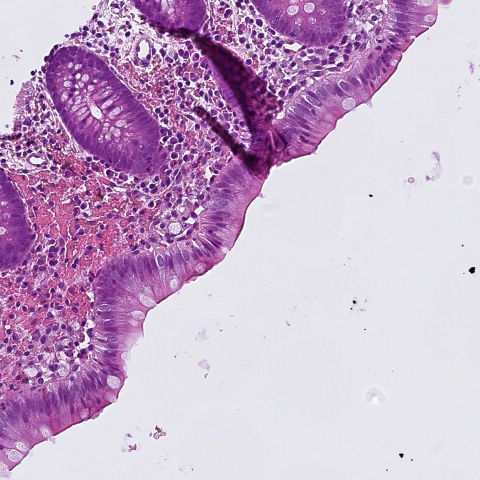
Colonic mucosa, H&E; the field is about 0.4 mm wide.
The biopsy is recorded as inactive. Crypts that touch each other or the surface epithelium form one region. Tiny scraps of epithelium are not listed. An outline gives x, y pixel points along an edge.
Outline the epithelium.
452,0 389,0 380,45 349,71 304,90 275,123 257,76 229,50 218,45 211,49 219,91 241,116 248,146 212,186 192,239 150,253 115,256 97,272 92,355 73,376 0,401 0,477 37,444 95,418 115,401 127,376 126,355 143,331 148,312 225,258 271,168 313,153 340,119 368,102 397,70 415,39 435,23 438,7
53,55 45,86 79,146 114,169 142,177 156,173 166,158 160,128 106,62 78,46
130,0 154,28 175,37 193,36 207,16 205,0
251,0 275,30 302,44 327,46 347,27 343,0
0,167 0,271 22,263 34,240 34,235 20,194 6,172
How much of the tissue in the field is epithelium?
About 45%.